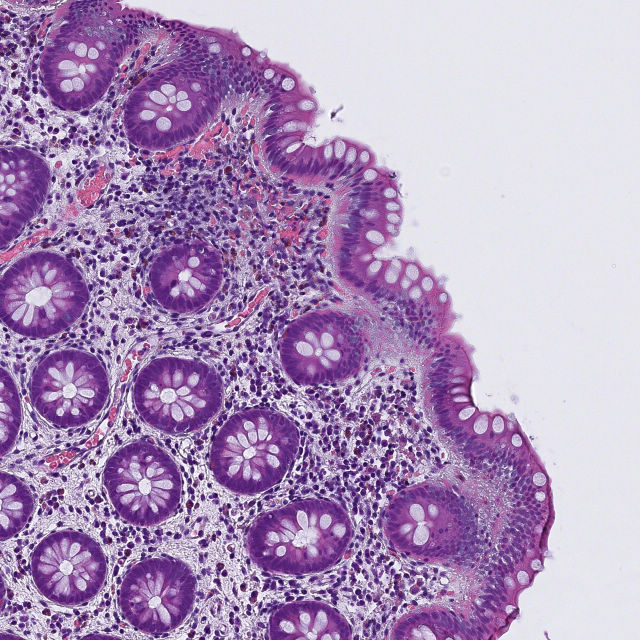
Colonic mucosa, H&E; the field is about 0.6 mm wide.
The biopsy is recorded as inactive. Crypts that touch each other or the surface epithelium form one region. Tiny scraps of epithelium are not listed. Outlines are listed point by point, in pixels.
Epithelium:
65,2 40,63 59,107 75,112 93,106 130,52 157,38 167,43 168,62 124,105 131,141 163,150 198,136 223,107 246,103 256,110 271,169 333,192 336,272 380,315 326,310 300,318 282,338 282,365 304,386 352,377 365,361 374,323 387,326 420,360 424,402 438,436 473,476 499,492 500,509 489,523 468,494 447,482 421,483 391,502 384,528 391,542 412,557 460,572 469,585 458,605 403,616 390,639 501,637 519,614 519,596 543,567 556,515 551,480 520,426 475,403 470,351 451,330 456,316 439,279 417,260 380,255 403,223 396,180 359,142 336,137 308,143 319,110 288,66 236,34 164,19 122,0
50,251 26,255 0,279 1,321 33,339 66,330 83,313 90,297 73,264
21,147 0,149 0,250 41,210 50,187 46,162
201,241 166,250 153,263 149,281 164,307 190,314 205,306 219,289 224,272 222,258
0,367 0,456 8,453 16,442 23,420 23,409 13,378
62,350 34,371 30,396 47,420 74,428 90,422 104,407 110,394 109,376 89,353
150,363 136,381 133,400 151,426 171,435 191,432 218,412 224,390 211,367 176,357
1,471 0,542 16,535 26,525 35,506 25,484 17,477
135,442 107,461 103,483 116,509 127,521 151,526 175,512 183,484 179,470 165,451 148,442
278,412 246,410 228,421 210,453 210,469 220,484 253,495 277,483 292,467 300,437
350,518 332,501 296,502 257,521 248,538 249,553 259,566 276,573 299,576 324,571 350,544 354,534
56,531 46,537 31,556 31,573 45,597 59,605 76,606 99,593 108,572 107,559 99,544 88,535 71,530
179,560 155,558 128,573 119,606 135,628 153,635 166,633 181,624 191,611 197,583 189,567
270,621 270,639 352,639 345,618 316,601 284,606
Epithelium makes up about 45% of the tissue, in 14 regions, 6 cut by the border.